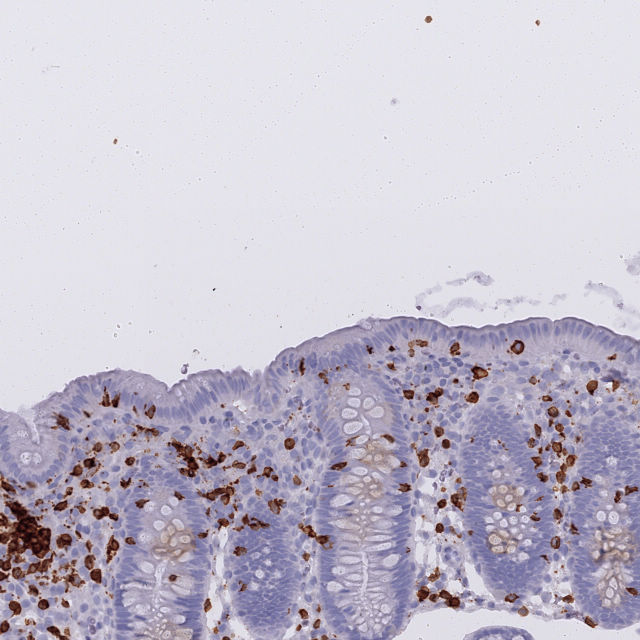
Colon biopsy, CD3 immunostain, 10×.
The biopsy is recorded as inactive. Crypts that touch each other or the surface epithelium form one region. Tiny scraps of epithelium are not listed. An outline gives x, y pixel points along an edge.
Epithelium makes up about 60% of the tissue, in 5 regions, 5 cut by the border.
Epithelium:
(639, 338) (576, 316) (480, 327) (412, 315) (370, 317) (285, 348) (263, 370) (202, 369) (169, 385) (146, 372) (115, 368) (72, 380) (32, 408) (32, 422) (0, 407) (0, 462) (18, 484) (38, 490) (66, 470) (78, 430) (102, 410) (190, 426) (237, 403) (273, 414) (298, 388) (327, 449) (314, 522) (322, 616) (341, 639) (394, 639) (411, 618) (419, 570) (415, 461) (405, 402) (378, 361) (421, 348) (495, 363) (459, 453) (459, 511) (470, 560) (487, 590) (518, 602) (540, 594) (549, 580) (560, 522) (550, 477) (519, 408) (522, 390) (538, 363) (556, 353) (639, 373)
(145, 461) (122, 498) (112, 639) (207, 639) (210, 512) (185, 472)
(256, 504) (229, 534) (223, 573) (249, 636) (279, 639) (294, 625) (303, 577) (288, 517) (276, 506)
(604, 408) (580, 429) (566, 567) (582, 613) (618, 631) (639, 620) (639, 433)
(464, 639) (535, 639) (530, 632) (521, 627) (512, 625) (492, 625) (478, 629)